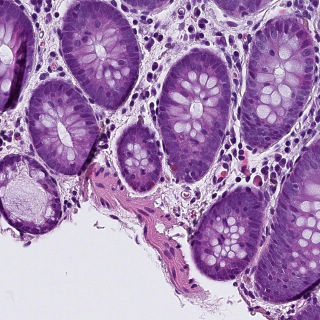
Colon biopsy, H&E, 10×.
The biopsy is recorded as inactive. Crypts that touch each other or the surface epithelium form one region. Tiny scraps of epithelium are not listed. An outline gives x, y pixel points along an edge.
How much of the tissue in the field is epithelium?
About 60%.
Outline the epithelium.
63,80 38,87 26,112 29,136 44,163 26,154 11,154 0,162 0,214 25,235 48,233 61,220 62,198 47,170 77,175 89,169 100,150 102,136 93,110; excluding 24,175 26,175 44,195 40,214 28,219 24,213 17,213 9,207 8,188
9,0 0,0 1,112 18,103 36,58 33,26 26,14
75,3 62,19 59,38 63,59 97,104 109,110 117,109 130,97 140,74 139,42 126,18 107,3 98,0
133,124 123,132 116,145 117,164 128,185 145,193 159,182 163,162 151,130 140,124
204,49 192,51 170,69 157,104 157,121 169,166 175,177 185,183 199,181 212,166 226,132 232,104 231,76 226,65 216,54
226,14 235,18 239,18 257,12 271,0 214,0
292,16 278,16 256,34 247,63 241,135 248,145 260,150 291,130 315,80 314,42 307,28
256,188 240,187 224,195 199,221 189,242 192,259 205,276 231,281 253,261 267,205 266,196
319,139 298,159 278,196 270,242 255,269 257,292 276,305 319,287